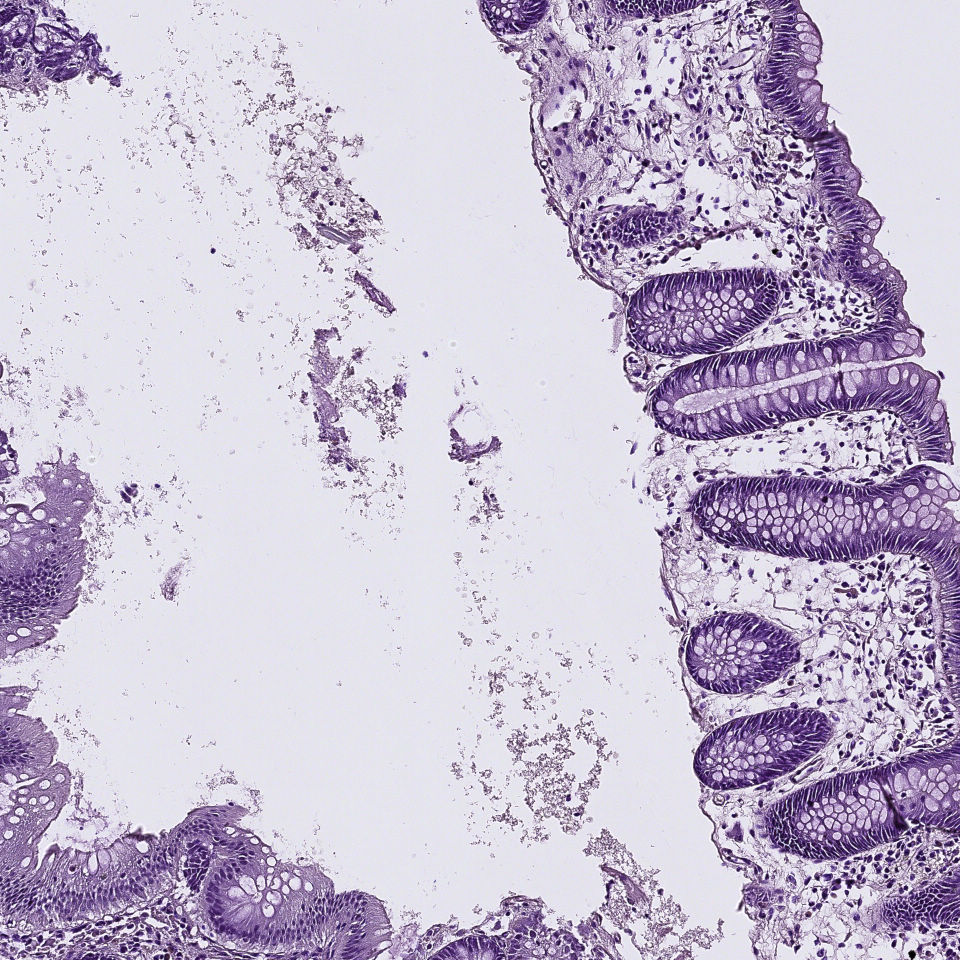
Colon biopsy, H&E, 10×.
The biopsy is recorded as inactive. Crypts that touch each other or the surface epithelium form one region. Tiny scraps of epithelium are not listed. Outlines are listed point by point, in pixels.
Epithelium makes up about 40% of the tissue, in 11 regions, 8 cut by the border.
Epithelium:
481,0 481,8 493,25 511,35 533,29 546,16 550,0
604,6 609,9 612,13 618,14 619,17 622,20 629,22 633,20 643,20 647,18 664,19 677,15 680,13 684,13 697,9 710,3 714,3 723,0 601,0
759,0 771,15 771,42 755,80 758,96 813,153 815,188 834,227 832,257 874,302 878,320 854,336 726,352 776,310 786,287 777,274 746,266 655,275 630,298 626,317 636,342 664,357 703,357 663,379 650,411 667,433 695,442 741,437 831,411 898,417 913,435 918,463 890,482 856,486 790,473 724,477 702,487 688,509 708,537 747,551 815,563 894,554 927,564 941,616 936,645 959,715 959,520 946,505 955,499 941,483 943,471 927,463 947,464 954,454 941,383 908,359 923,347 911,344 917,328 904,306 907,286 874,246 881,218 859,194 863,179 848,139 828,120 817,78 823,54 819,29 800,0; excluding 763,389 761,393 752,393 742,399 717,399 714,406 705,412 688,413 677,409 677,404 681,400 691,395 697,395 703,392 749,390 756,387 761,387
611,228 616,242 625,249 637,250 667,237 676,230 680,218 674,212 638,207 626,211
74,471 45,481 45,499 31,508 0,491 0,659 50,632 79,597 92,498
685,650 686,666 695,682 728,696 751,693 774,682 802,654 800,643 788,630 750,612 726,612 692,630
0,689 0,786 11,789 0,808 0,918 79,922 145,900 182,874 196,885 207,873 197,911 224,940 259,951 334,940 332,959 375,959 390,948 390,922 377,898 337,892 316,867 284,863 241,825 243,808 232,802 195,809 168,834 118,840 105,862 56,846 39,859 38,844 72,776 55,761 44,725
836,725 826,712 806,708 736,718 703,741 693,769 700,781 720,792 755,787 815,757 828,745
959,731 942,750 840,772 756,812 754,828 774,849 819,863 893,842 910,822 959,837
959,867 925,888 916,888 885,901 879,909 882,922 901,931 958,924
584,945 571,930 563,926 556,929 549,927 543,922 540,915 532,913 512,924 509,942 505,947 500,947 488,938 470,935 444,947 429,959 586,959